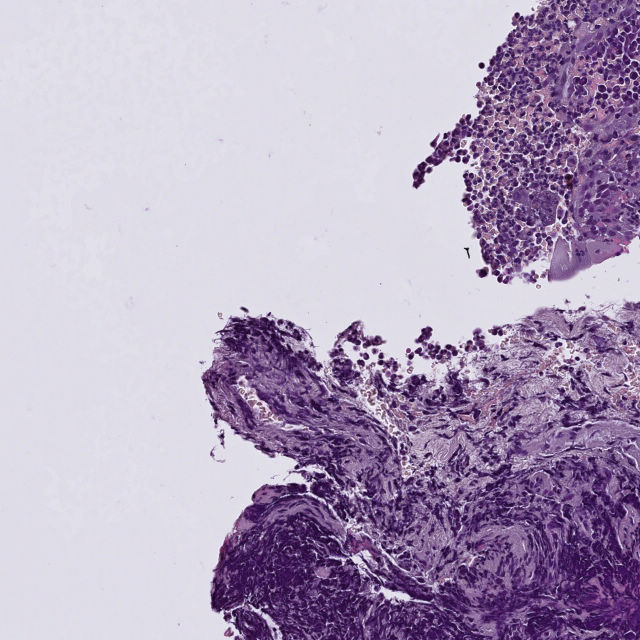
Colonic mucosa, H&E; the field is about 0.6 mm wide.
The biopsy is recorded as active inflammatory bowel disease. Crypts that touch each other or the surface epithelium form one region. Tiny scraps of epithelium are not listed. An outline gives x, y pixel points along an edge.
There is no epithelium in this field.